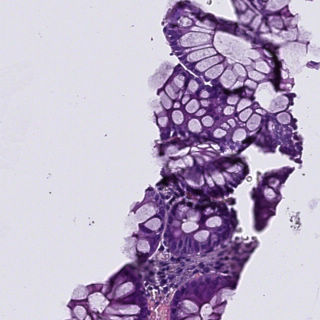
Colonic mucosa, H&E; the field is about 0.3 mm wide.
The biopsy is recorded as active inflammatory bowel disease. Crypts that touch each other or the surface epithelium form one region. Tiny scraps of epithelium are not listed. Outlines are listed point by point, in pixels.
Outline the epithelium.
291,0 230,0 234,20 190,1 168,13 164,32 179,63 155,115 162,177 130,207 138,218 126,239 131,260 71,297 66,319 147,319 140,271 157,247 202,256 238,230 225,199 249,174 243,152 254,146 300,160 304,141 290,107 271,111 256,97 264,85 281,90 274,38 291,28
292,167 284,166 258,174 257,183 250,192 253,227 256,231 262,231 275,215 282,197 281,188 293,172
240,278 237,275 208,277 181,286 170,305 170,319 221,319 227,305 225,292 235,290
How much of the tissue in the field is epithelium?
About 75%.